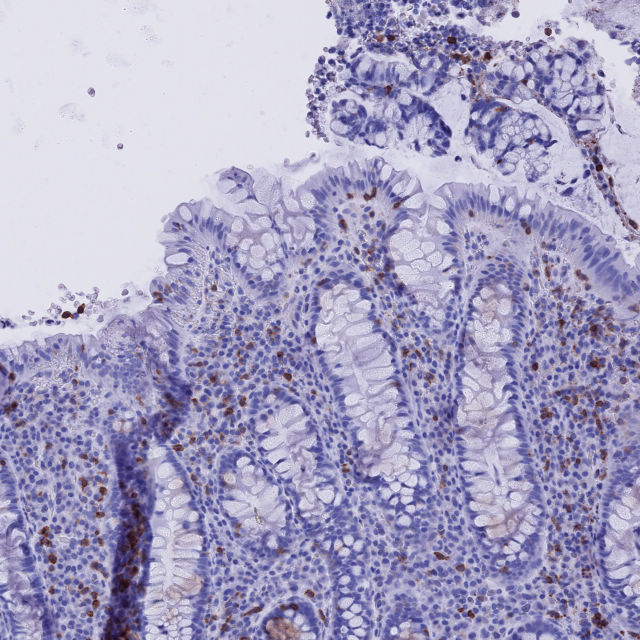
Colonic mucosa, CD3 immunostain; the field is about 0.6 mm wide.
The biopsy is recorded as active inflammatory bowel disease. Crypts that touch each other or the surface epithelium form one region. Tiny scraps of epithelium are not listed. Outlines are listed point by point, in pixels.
Epithelium makes up about 50% of the tissue, in 8 regions, 7 cut by the border.
Epithelium:
584,41 559,49 532,45 493,71 477,73 470,87 465,142 487,156 503,177 521,169 527,188 449,182 429,193 415,176 381,156 359,161 367,153 365,146 431,159 452,157 453,132 431,97 455,79 458,67 435,52 402,62 355,57 343,71 347,95 327,107 326,132 347,155 343,165 328,166 288,193 240,169 227,170 216,187 241,212 206,200 184,202 173,211 160,240 165,271 151,285 148,308 134,316 116,315 83,335 57,333 0,349 0,393 24,376 64,365 107,397 102,425 119,489 139,507 143,519 138,587 142,639 207,639 211,562 205,519 188,473 159,433 155,400 180,385 181,348 201,284 203,251 215,246 256,298 278,301 287,291 290,271 331,247 335,213 348,200 374,201 385,208 387,228 380,249 387,282 432,337 443,336 454,324 463,292 468,227 485,224 500,234 469,297 447,419 454,430 464,510 491,575 501,583 517,582 542,565 547,508 520,409 518,371 530,312 528,249 537,244 566,255 619,304 639,296 639,253 630,263 593,222 527,188 549,172 557,137 547,118 526,109 525,103 551,112 577,142 596,144 605,134 605,93
335,271 311,292 306,339 332,388 358,477 371,487 394,529 420,542 436,523 431,460 414,421 398,346 363,279
0,446 0,598 10,638 55,639 55,623 31,548 17,482
266,388 253,395 248,412 250,432 265,458 246,449 223,455 215,473 219,509 240,545 263,560 275,560 290,550 295,513 332,578 330,639 371,639 374,622 365,590 369,543 350,511 314,415 283,389
631,437 614,456 607,479 597,552 604,587 623,608 626,622 639,628 639,437
314,610 303,602 291,602 266,616 255,639 322,639
381,639 432,638 421,610 416,603 406,599 399,603 390,614
507,639 569,638 556,626 551,625 543,620 536,620 531,623 525,623 517,629 512,636